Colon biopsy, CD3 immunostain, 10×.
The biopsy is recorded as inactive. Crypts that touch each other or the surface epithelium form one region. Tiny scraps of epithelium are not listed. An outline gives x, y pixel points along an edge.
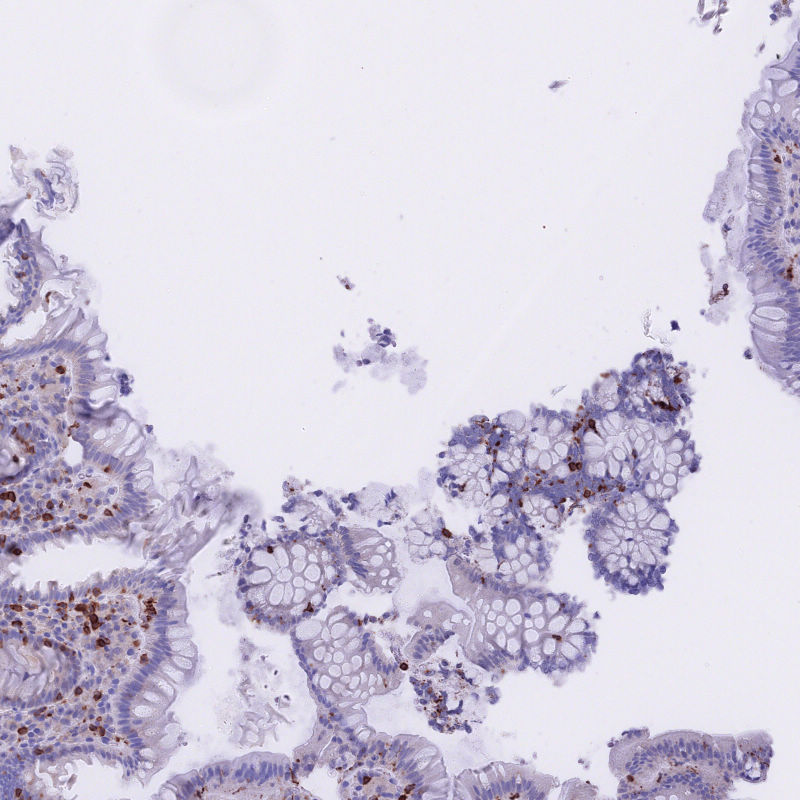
Epithelium:
799,28 790,50 764,70 759,90 744,105 747,210 734,253 752,297 755,350 766,372 798,398 799,277 782,238 780,151 787,145 799,150
5,202 0,248 5,246 6,289 17,301 0,309 0,368 43,356 70,363 68,435 80,445 81,457 119,487 119,497 88,523 0,533 0,602 62,606 117,595 134,599 146,622 144,649 114,701 121,749 45,745 0,757 0,799 74,799 63,789 77,780 77,760 120,766 123,783 145,786 173,754 170,708 194,683 201,663 182,577 248,500 216,479 206,480 195,457 174,495 159,491 147,457 153,431 118,402 133,393 133,377 104,364 111,361 108,335 97,316 85,313 77,294 71,298 50,288 41,294 46,282 65,281 72,272 43,241 45,228 34,231 24,218 16,221 18,207; excluding 145,560 137,568 116,568 105,578 102,573 96,572 73,587 61,587 58,581 50,580 44,591 40,589 39,583 29,590 23,582 16,587 13,582 20,574 9,568 11,564 21,566 29,556 36,554 38,548 46,551 48,544 62,549 65,544 80,539 86,545 91,545 95,538 106,542 113,539 135,557 141,556; excluding 43,308 47,313 46,323 31,339 18,339 11,345 3,344 2,339 11,327 23,324 25,317 30,312 35,311 39,307
56,148 53,150 56,156 46,160 50,165 46,170 35,167 30,172 40,185 29,185 36,201 32,208 39,217 49,220 65,211 72,213 79,202 78,182 72,179 72,167 66,164 70,156
670,353 645,350 630,369 605,375 578,415 534,405 528,416 509,411 453,434 438,482 453,498 470,496 485,510 487,526 474,530 472,546 464,549 443,523 414,517 404,525 411,560 443,562 454,594 467,606 419,603 404,649 415,665 455,637 465,657 491,675 528,668 569,674 586,666 597,635 582,608 540,584 551,567 542,527 560,526 584,500 598,503 585,539 605,582 630,595 662,583 679,532 666,503 701,462 680,423 682,403 667,374
50,431 28,422 12,423 0,412 0,486 27,476 57,454
285,481 288,500 281,509 300,525 253,546 236,594 248,619 289,637 317,720 290,756 254,750 175,773 151,799 299,786 316,769 358,762 392,772 409,799 548,799 558,786 549,774 504,761 450,774 440,748 426,737 389,734 368,723 371,701 396,693 405,677 362,616 343,604 330,610 327,600 345,583 386,594 400,584 398,545 379,529 405,519 410,495 405,487 373,482 347,493 303,494
0,629 0,709 51,704 78,685 82,666 75,649 24,629
609,756 618,799 729,799 736,782 766,779 774,751 765,735 631,731
561,790 565,799 593,799 592,790 583,782 568,783
Epithelium makes up about 65% of the tissue, in 9 regions, 7 cut by the border.